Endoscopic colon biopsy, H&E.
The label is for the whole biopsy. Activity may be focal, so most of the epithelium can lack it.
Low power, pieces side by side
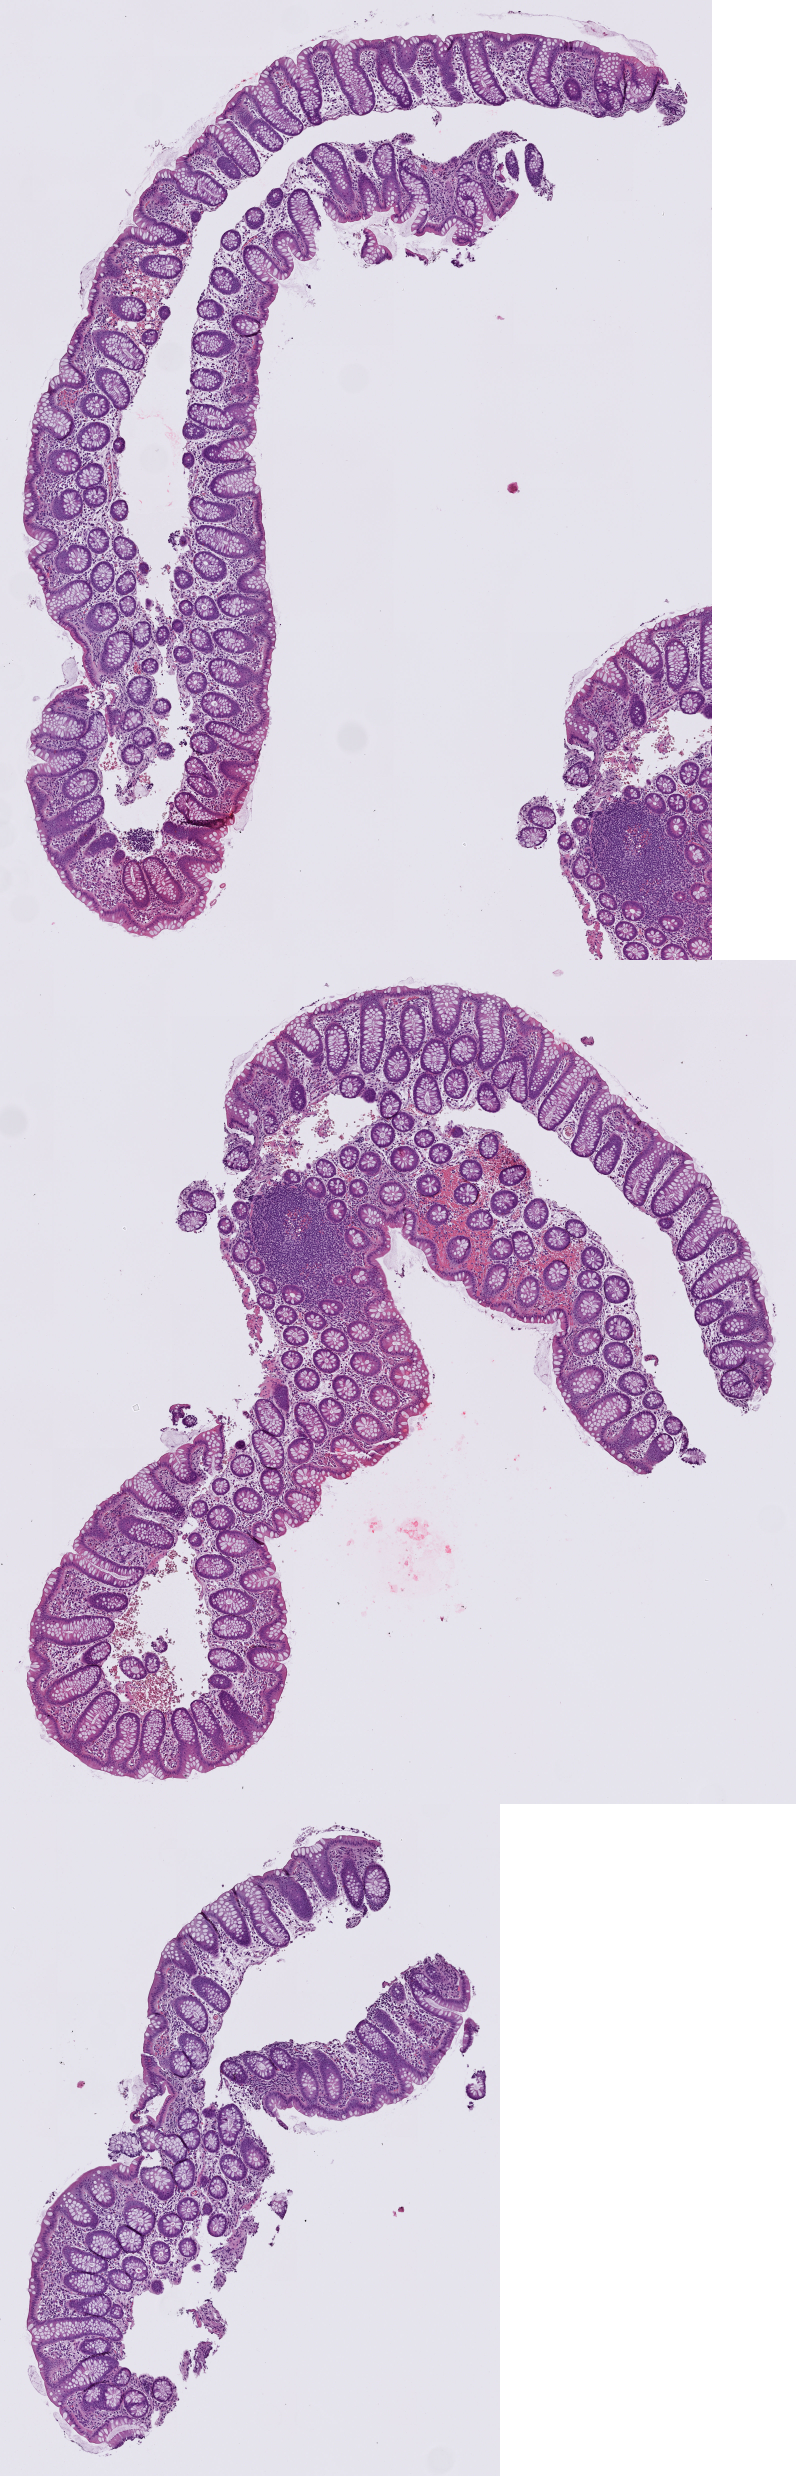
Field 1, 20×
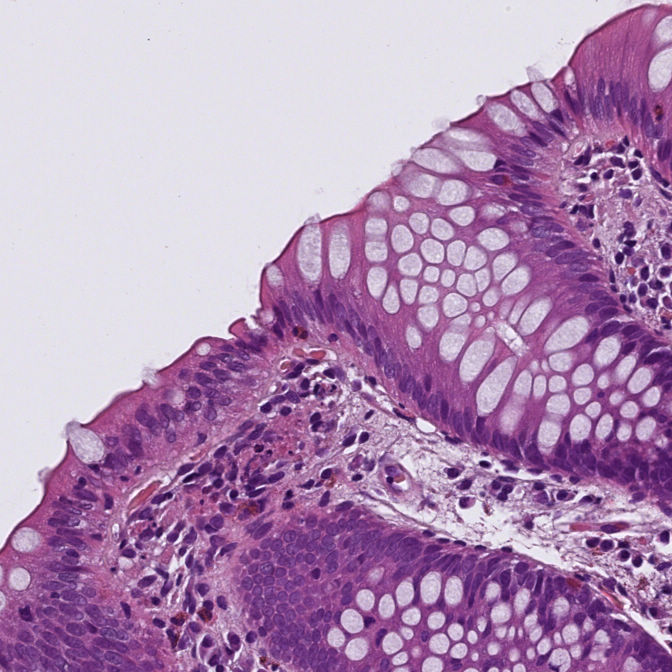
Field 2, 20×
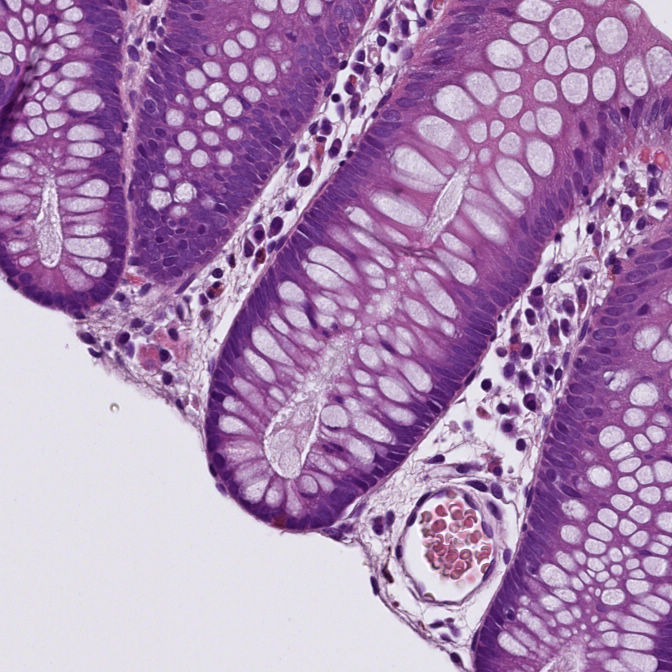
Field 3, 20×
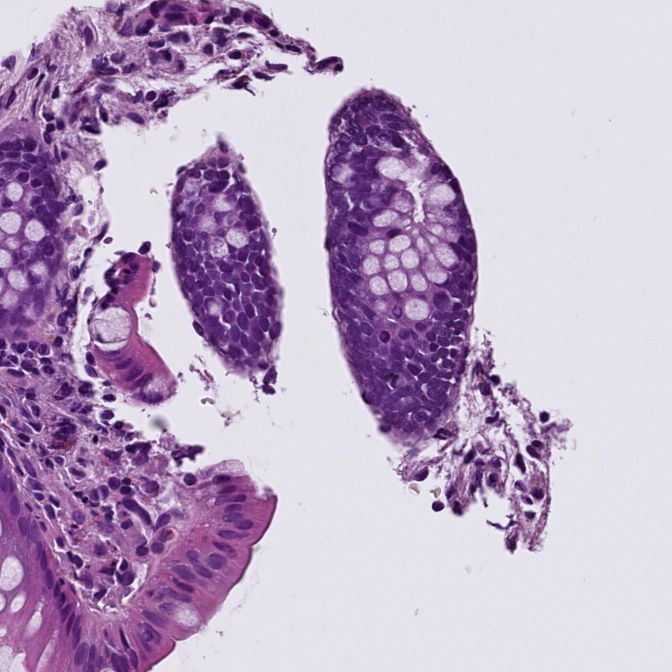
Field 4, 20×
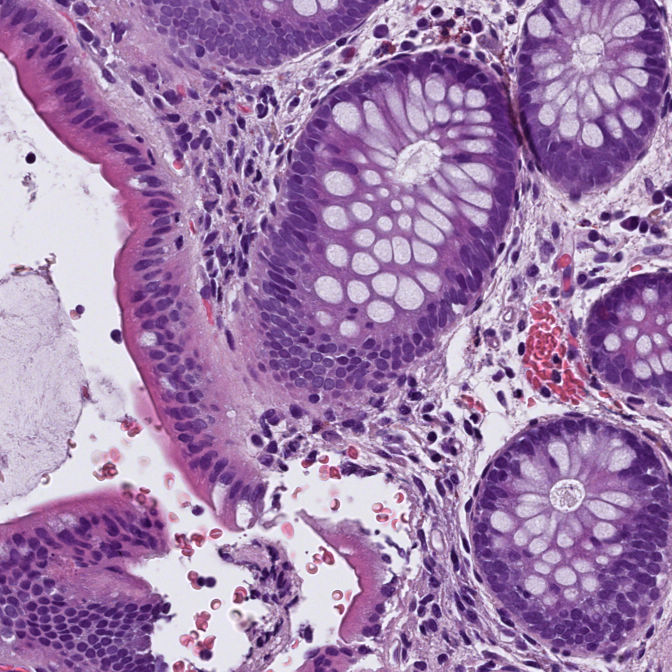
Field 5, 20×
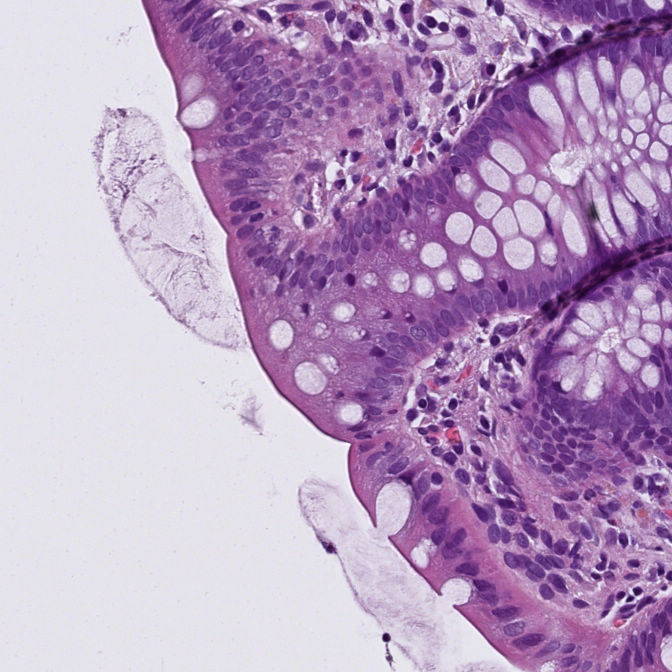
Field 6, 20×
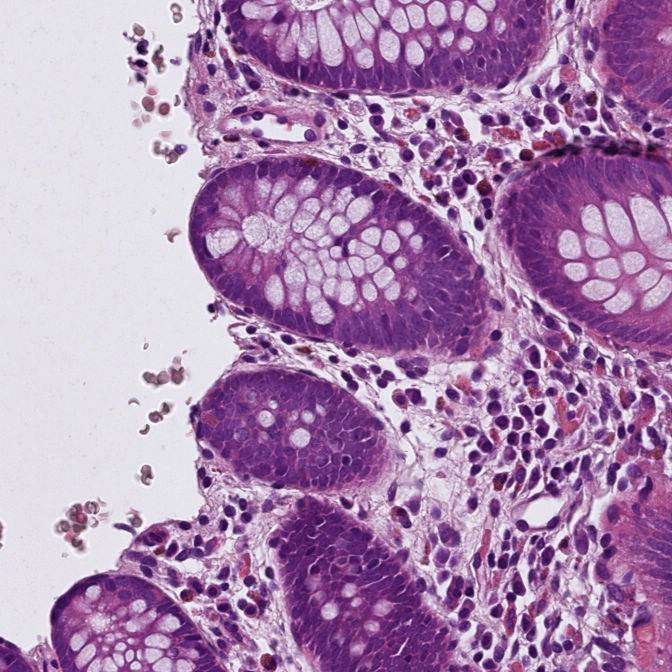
Colonic mucosa without active inflammation.